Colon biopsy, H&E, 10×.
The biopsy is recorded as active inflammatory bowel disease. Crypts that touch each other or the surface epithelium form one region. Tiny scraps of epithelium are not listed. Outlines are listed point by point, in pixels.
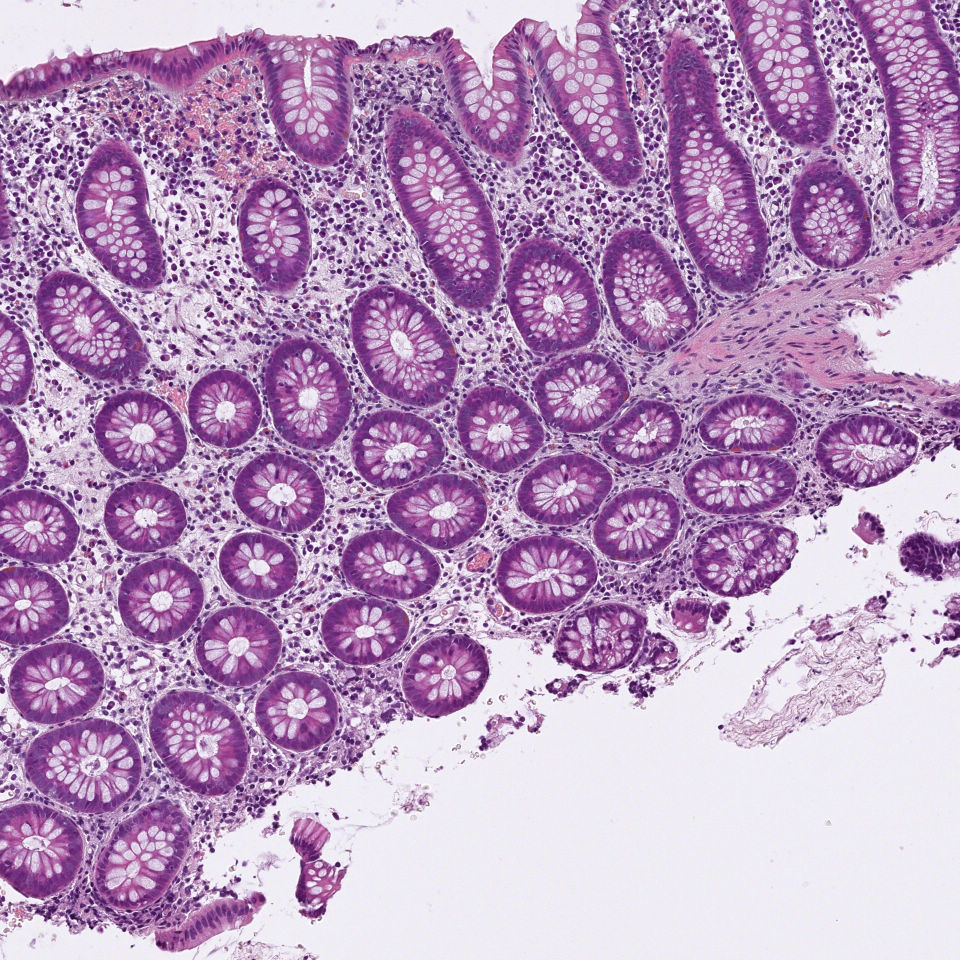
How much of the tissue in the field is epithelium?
About 50%.
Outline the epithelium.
(644, 168) (624, 69) (611, 32) (612, 16) (630, 0) (587, 0) (572, 49) (544, 22) (522, 19) (495, 48) (489, 87) (478, 65) (448, 28) (429, 36) (385, 39) (364, 48) (342, 36) (272, 35) (255, 29) (170, 49) (100, 53) (87, 49) (81, 55) (72, 52) (25, 68) (6, 83) (0, 78) (0, 109) (8, 102) (42, 97) (70, 85) (123, 73) (138, 74) (178, 93) (222, 64) (250, 60) (262, 73) (272, 119) (287, 145) (303, 159) (324, 167) (346, 148) (353, 110) (351, 65) (382, 64) (394, 56) (430, 56) (444, 68) (466, 133) (490, 155) (513, 162) (521, 157) (531, 126) (530, 85) (523, 60) (527, 49) (556, 114) (602, 177) (625, 188)
(399, 111) (388, 130) (387, 152) (402, 211) (447, 296) (470, 311) (484, 308) (496, 295) (502, 263) (491, 209) (449, 141) (420, 115)
(681, 36) (663, 70) (676, 219) (704, 274) (724, 292) (742, 294) (762, 276) (768, 231) (749, 161) (722, 127) (715, 75) (696, 43)
(725, 0) (743, 63) (770, 124) (795, 145) (821, 146) (833, 134) (837, 117) (814, 35) (811, 0)
(845, 0) (886, 98) (897, 214) (918, 232) (959, 212) (959, 72) (931, 1)
(0, 147) (0, 243) (4, 243) (11, 237) (12, 221) (8, 210) (6, 188) (0, 157)
(107, 143) (82, 177) (75, 206) (78, 230) (112, 276) (132, 288) (150, 289) (163, 280) (166, 265) (148, 214) (145, 174) (124, 146)
(267, 178) (249, 191) (241, 207) (242, 257) (267, 289) (291, 293) (305, 274) (311, 257) (311, 231) (305, 208) (295, 191) (280, 180)
(532, 240) (517, 250) (509, 266) (506, 289) (513, 320) (528, 346) (539, 354) (583, 347) (601, 324) (592, 279) (557, 244)
(627, 229) (606, 248) (604, 293) (620, 333) (656, 354) (684, 340) (697, 324) (698, 307) (660, 242) (641, 229)
(816, 162) (795, 186) (791, 230) (810, 260) (824, 268) (846, 269) (869, 251) (870, 216) (855, 181) (830, 162)
(0, 311) (0, 404) (12, 406) (27, 395) (35, 365) (25, 334)
(46, 280) (36, 297) (38, 321) (61, 360) (106, 381) (126, 381) (144, 369) (148, 351) (135, 326) (94, 285) (68, 272)
(219, 370) (194, 386) (188, 401) (188, 417) (201, 439) (228, 449) (243, 444) (255, 434) (263, 409) (251, 383) (237, 373)
(290, 339) (273, 353) (265, 370) (274, 423) (287, 441) (301, 448) (331, 445) (353, 404) (347, 377) (335, 357) (319, 344)
(368, 290) (354, 306) (351, 319) (354, 347) (366, 374) (381, 392) (404, 403) (427, 407) (442, 401) (454, 384) (458, 360) (439, 319) (419, 300) (394, 287); excluding (394, 331) (400, 331) (406, 335) (413, 351) (413, 354) (410, 357) (403, 358) (394, 350) (391, 343) (391, 335)
(601, 354) (568, 356) (539, 375) (535, 397) (543, 416) (555, 428) (574, 434) (591, 432) (622, 407) (630, 392) (627, 380) (618, 366)
(0, 498) (0, 549) (16, 559) (46, 565) (63, 561) (73, 552) (80, 529) (60, 500) (34, 489) (15, 491)
(0, 411) (1, 490) (16, 483) (25, 475) (30, 460) (24, 436) (15, 423)
(113, 398) (95, 422) (96, 443) (108, 462) (138, 474) (162, 474) (173, 469) (188, 448) (177, 413) (161, 399) (143, 391)
(128, 483) (105, 506) (104, 523) (113, 541) (134, 553) (151, 553) (174, 544) (187, 523) (178, 495) (157, 483)
(251, 461) (240, 473) (233, 491) (237, 504) (249, 519) (293, 534) (309, 527) (321, 515) (326, 495) (310, 467) (282, 453) (263, 454); excluding (268, 492) (276, 484) (285, 484) (294, 491) (296, 498) (289, 504) (284, 501) (276, 504) (268, 497)
(385, 410) (368, 417) (352, 444) (355, 467) (380, 488) (408, 485) (391, 498) (388, 514) (397, 527) (417, 539) (391, 530) (363, 534) (348, 546) (342, 568) (358, 589) (407, 601) (430, 592) (441, 571) (421, 543) (439, 550) (462, 545) (484, 524) (488, 504) (475, 483) (460, 475) (418, 482) (443, 460) (443, 439) (425, 420)
(482, 386) (467, 397) (458, 415) (460, 442) (481, 466) (507, 472) (540, 449) (544, 431) (534, 411) (519, 396) (503, 387)
(608, 470) (581, 454) (549, 458) (523, 480) (517, 505) (528, 517) (546, 525) (577, 524) (595, 511) (609, 493) (613, 482)
(674, 498) (652, 488) (620, 494) (602, 511) (594, 527) (594, 539) (600, 550) (623, 562) (637, 562) (658, 554) (676, 538) (681, 522)
(672, 406) (654, 400) (641, 401) (603, 434) (601, 446) (613, 458) (636, 467) (666, 457) (677, 447) (683, 433) (682, 423)
(776, 399) (736, 395) (705, 415) (699, 424) (701, 436) (725, 453) (701, 460) (685, 479) (686, 495) (699, 509) (721, 516) (754, 515) (779, 507) (793, 494) (798, 479) (785, 460) (761, 455) (787, 445) (797, 429) (791, 411)
(815, 447) (826, 473) (859, 490) (883, 484) (911, 466) (920, 442) (885, 417) (852, 415) (829, 426)
(43, 570) (15, 567) (0, 572) (0, 641) (26, 645) (56, 633) (67, 623) (67, 596) (59, 582)
(155, 559) (136, 567) (122, 581) (118, 606) (133, 634) (151, 643) (166, 643) (191, 627) (202, 609) (205, 591) (184, 564)
(231, 607) (206, 622) (195, 653) (203, 669) (216, 681) (232, 687) (246, 686) (260, 680) (274, 667) (282, 638) (274, 623) (260, 612)
(223, 548) (220, 571) (227, 583) (245, 597) (268, 600) (294, 585) (299, 568) (291, 549) (276, 538) (261, 533) (244, 533) (231, 539)
(327, 612) (322, 623) (324, 641) (333, 654) (356, 666) (389, 659) (409, 630) (404, 612) (373, 598) (346, 598)
(464, 635) (433, 638) (410, 659) (403, 675) (405, 694) (413, 707) (427, 716) (454, 713) (473, 703) (490, 675) (488, 658) (481, 645)
(515, 543) (499, 562) (497, 582) (506, 601) (518, 610) (535, 615) (559, 612) (594, 585) (594, 560) (573, 541) (534, 536)
(576, 615) (561, 629) (556, 655) (576, 670) (604, 676) (626, 667) (635, 672) (645, 666) (646, 671) (628, 688) (640, 703) (653, 696) (655, 687) (647, 683) (652, 674) (666, 673) (680, 661) (675, 645) (661, 634) (644, 636) (646, 618) (632, 607) (608, 603)
(669, 614) (673, 625) (679, 630) (699, 632) (705, 630) (707, 619) (710, 616) (715, 624) (720, 623) (730, 607) (726, 601) (715, 605) (685, 598) (676, 602) (671, 607)
(797, 534) (760, 521) (727, 522) (698, 540) (693, 569) (703, 586) (715, 594) (736, 599) (771, 586) (791, 568) (799, 551)
(865, 513) (859, 517) (859, 525) (855, 531) (863, 540) (868, 543) (872, 543) (883, 537) (884, 530) (876, 517) (869, 513)
(901, 547) (902, 562) (912, 573) (936, 581) (959, 577) (959, 540) (943, 542) (930, 534) (917, 533)
(956, 593) (951, 596) (945, 605) (946, 609) (943, 615) (948, 619) (948, 622) (934, 635) (933, 642) (938, 644) (941, 639) (953, 641) (959, 638) (959, 595)
(92, 652) (73, 643) (55, 643) (21, 658) (9, 680) (9, 693) (19, 712) (47, 725) (90, 710) (104, 687) (102, 667)
(39, 737) (25, 754) (26, 773) (42, 792) (76, 811) (113, 811) (139, 784) (139, 749) (112, 721) (81, 722)
(168, 693) (151, 713) (153, 746) (174, 777) (205, 797) (227, 794) (249, 760) (239, 719) (228, 706) (199, 691)
(290, 671) (261, 695) (256, 705) (256, 718) (271, 742) (302, 752) (319, 746) (332, 736) (338, 723) (338, 706) (334, 694) (320, 678) (311, 673)
(23, 803) (0, 814) (0, 876) (19, 892) (38, 899) (55, 894) (74, 879) (84, 842) (62, 813)
(173, 803) (154, 803) (121, 824) (97, 860) (95, 881) (114, 907) (145, 907) (161, 896) (190, 846) (191, 832) (184, 813)
(266, 898) (260, 892) (255, 892) (244, 899) (217, 900) (184, 924) (160, 932) (155, 938) (155, 944) (160, 950) (172, 953) (196, 948) (226, 929) (241, 929) (249, 924)
(297, 818) (288, 838) (300, 856) (300, 874) (294, 896) (301, 907) (298, 910) (300, 915) (313, 924) (316, 920) (321, 920) (327, 910) (328, 900) (340, 889) (346, 868) (339, 869) (321, 858) (322, 849) (329, 840) (327, 829) (312, 818)